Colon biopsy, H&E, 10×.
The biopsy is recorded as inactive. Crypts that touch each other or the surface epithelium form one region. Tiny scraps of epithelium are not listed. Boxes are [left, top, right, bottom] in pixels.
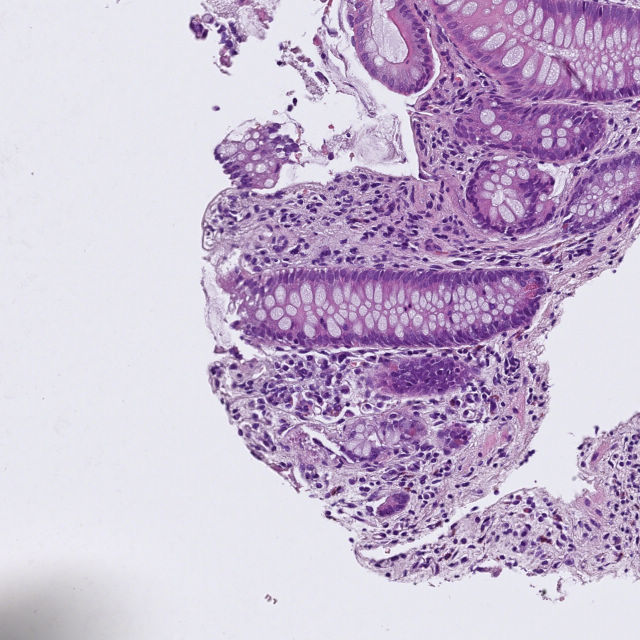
Epithelium:
[214, 122, 297, 195]
[345, 0, 436, 96]
[428, 0, 639, 237]
[560, 151, 639, 237]
[220, 266, 549, 350]
[377, 355, 471, 398]
[336, 412, 428, 464]
[377, 491, 409, 518]
[431, 425, 472, 455]
Epithelium makes up about 35% of the tissue, in 9 regions, 3 cut by the border.